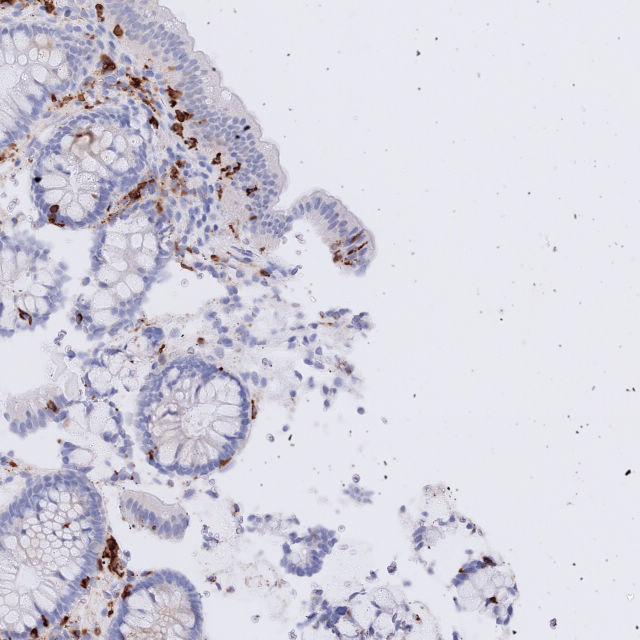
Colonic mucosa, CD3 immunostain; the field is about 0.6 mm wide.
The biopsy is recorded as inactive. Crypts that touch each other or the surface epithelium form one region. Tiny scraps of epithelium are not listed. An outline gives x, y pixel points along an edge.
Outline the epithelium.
78,34 46,21 0,25 0,69 15,65 21,70 19,81 0,98 0,156 31,132 49,107 75,90 87,55
87,109 66,118 37,147 30,190 37,211 55,227 95,231 81,284 97,289 91,297 80,293 67,318 96,346 56,353 52,382 10,394 2,415 8,430 24,439 50,422 68,431 76,421 70,409 81,404 83,435 93,431 90,421 103,402 109,407 104,423 111,421 116,432 100,435 131,460 130,468 138,442 160,474 207,478 223,472 245,448 254,421 251,392 211,358 177,355 151,370 129,416 134,440 123,427 124,414 112,400 119,390 111,381 117,378 126,392 133,391 122,382 138,378 133,346 144,339 157,353 166,340 158,319 149,319 142,306 153,285 168,279 174,214 157,200 110,210 140,182 157,151 162,124 153,110 134,102; excluding 214,405 216,409 212,414 212,419 208,425 199,430 194,429 193,430 194,432 190,434 188,426 190,425 193,427 194,425 191,423 189,412 194,408 204,404
93,0 99,19 158,69 154,76 223,171 225,216 240,242 270,252 286,243 294,221 305,219 336,264 363,276 376,255 375,236 340,199 316,189 286,209 274,208 288,182 279,148 262,138 256,116 222,84 209,56 194,49 186,24 159,0
27,230 12,234 0,230 0,337 10,339 19,331 33,332 37,326 45,328 50,316 64,308 68,300 63,289 71,279 66,273 68,265 60,261 48,269 52,246
90,446 63,440 60,468 30,479 0,512 0,639 36,639 67,620 98,582 110,525 107,499 88,475 97,458
117,497 118,508 125,519 164,540 179,540 190,525 189,515 184,510 143,493 127,491
196,587 177,571 154,571 126,589 106,639 201,639 203,609
336,532 324,526 313,527 302,535 291,532 282,544 280,566 287,574 297,577 317,574 322,569 324,558 332,553 339,541
321,620 325,630 329,631 335,639 369,639 367,632 356,619 354,610 347,604 336,606
434,523 422,521 411,527 412,531 410,536 417,552 424,547 431,547 438,538 444,537 444,532
469,555 450,580 450,584 445,586 448,590 455,587 459,594 452,596 454,607 457,610 466,611 468,609 466,602 478,599 476,608 480,613 487,611 497,624 506,625 514,613 514,602 519,597 519,590 511,569 505,574 496,568 510,564 506,563 500,555 495,557 490,552 482,553 477,558
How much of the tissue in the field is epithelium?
About 60%.